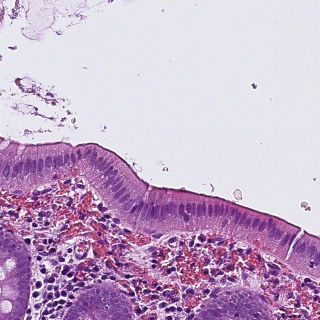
Colonic mucosa, H&E; the field is about 0.3 mm wide.
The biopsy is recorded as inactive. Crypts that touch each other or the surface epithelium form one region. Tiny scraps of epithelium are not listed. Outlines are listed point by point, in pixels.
Epithelium makes up about 40% of the tissue, in 4 regions, 4 cut by the border.
Epithelium:
0,231 0,319 25,319 31,296 31,258 16,237
0,135 0,188 28,190 64,178 83,178 135,230 150,235 222,233 319,279 319,237 283,219 212,195 153,186 120,157 96,144 19,144
129,301 119,289 103,284 84,292 64,319 133,319
273,318 268,303 263,296 253,290 237,288 228,289 211,298 194,319